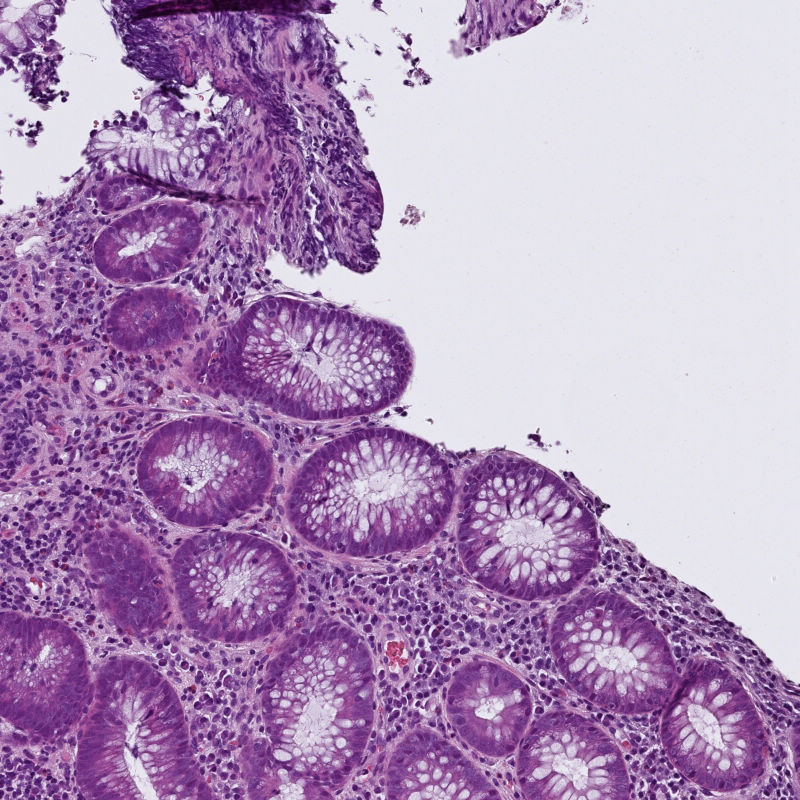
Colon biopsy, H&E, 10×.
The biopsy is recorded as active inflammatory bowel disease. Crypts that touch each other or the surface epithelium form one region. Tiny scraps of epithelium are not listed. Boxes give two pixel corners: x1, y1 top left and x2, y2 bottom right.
Epithelium makes up about 45% of the tissue, in 16 regions, 7 cut by the border.
Epithelium:
x1=0 y1=0 x2=63 y2=62
x1=88 y1=87 x2=226 y2=212
x1=244 y1=0 x2=334 y2=18
x1=93 y1=202 x2=204 y2=283
x1=106 y1=288 x2=201 y2=354
x1=183 y1=295 x2=414 y2=422
x1=137 y1=416 x2=275 y2=528
x1=285 y1=426 x2=601 y2=601
x1=0 y1=611 x2=93 y2=739
x1=86 y1=529 x2=170 y2=633
x1=170 y1=531 x2=299 y2=644
x1=238 y1=614 x2=376 y2=799
x1=550 y1=591 x2=770 y2=793
x1=75 y1=656 x2=220 y2=799
x1=386 y1=729 x2=502 y2=799
x1=446 y1=660 x2=632 y2=799